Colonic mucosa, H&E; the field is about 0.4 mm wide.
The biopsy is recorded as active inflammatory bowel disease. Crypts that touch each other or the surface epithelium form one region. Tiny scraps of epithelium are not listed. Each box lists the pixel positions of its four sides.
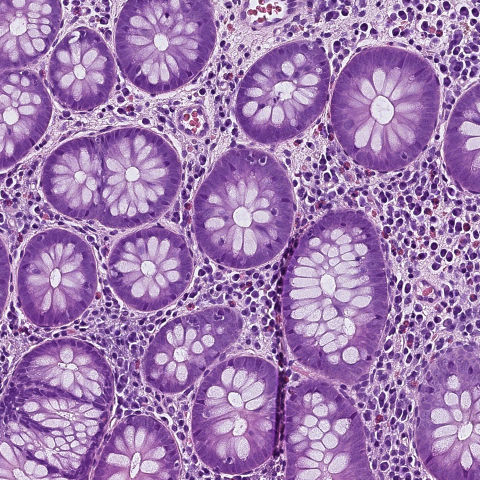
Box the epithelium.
left=0, top=0, right=63, bottom=170
left=41, top=127, right=182, bottom=229
left=48, top=28, right=117, bottom=112
left=115, top=0, right=217, bottom=95
left=234, top=41, right=441, bottom=173
left=444, top=84, right=479, bottom=193
left=0, top=237, right=11, bottom=319
left=17, top=229, right=98, bottom=327
left=109, top=228, right=194, bottom=312
left=194, top=148, right=295, bottom=269
left=280, top=210, right=389, bottom=383
left=0, top=338, right=181, bottom=479
left=143, top=307, right=243, bottom=394
left=191, top=355, right=376, bottom=479
left=415, top=346, right=479, bottom=479
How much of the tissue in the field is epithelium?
About 60%.